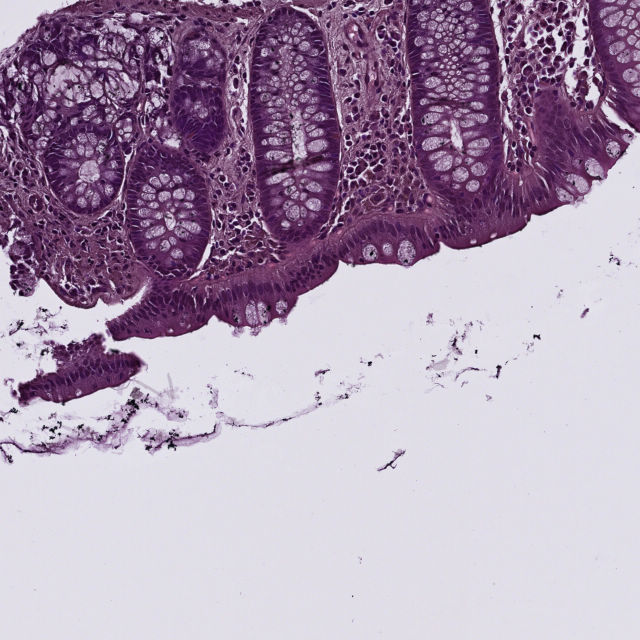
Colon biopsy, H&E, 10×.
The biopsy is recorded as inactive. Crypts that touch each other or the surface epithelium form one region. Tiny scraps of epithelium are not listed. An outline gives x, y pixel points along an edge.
Epithelium makes up about 60% of the tissue, in 2 regions, 1 cut by the border.
Epithelium:
(639, 0) (588, 0) (612, 89) (589, 112) (545, 90) (535, 106) (536, 157) (524, 175) (505, 165) (490, 1) (406, 0) (413, 146) (433, 203) (420, 216) (380, 214) (323, 241) (315, 237) (333, 207) (342, 142) (328, 44) (309, 15) (273, 7) (252, 44) (248, 116) (262, 215) (287, 256) (217, 282) (191, 278) (212, 233) (210, 187) (192, 157) (209, 160) (229, 130) (229, 59) (214, 30) (196, 26) (176, 49) (167, 23) (140, 8) (58, 18) (4, 69) (0, 86) (65, 208) (92, 218) (124, 193) (125, 230) (149, 282) (140, 301) (107, 324) (109, 337) (174, 338) (212, 318) (256, 327) (286, 318) (341, 263) (411, 265) (443, 246) (461, 251) (514, 234) (533, 216) (583, 200) (639, 134)
(142, 363) (133, 353) (107, 351) (99, 344) (56, 371) (25, 384) (20, 397) (24, 402) (62, 404) (126, 383) (140, 371)